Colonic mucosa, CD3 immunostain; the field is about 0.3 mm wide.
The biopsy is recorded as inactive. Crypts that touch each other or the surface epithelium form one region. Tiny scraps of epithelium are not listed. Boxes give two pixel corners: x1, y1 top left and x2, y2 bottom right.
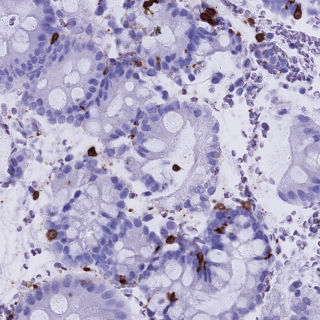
Epithelium:
x1=0 y1=0 x2=319 y2=319
x1=261 y1=0 x2=314 y2=21
x1=275 y1=110 x2=319 y2=208
x1=0 y1=147 x2=34 y2=194
Epithelium makes up about 65% of the tissue, in 4 regions, 4 cut by the border.